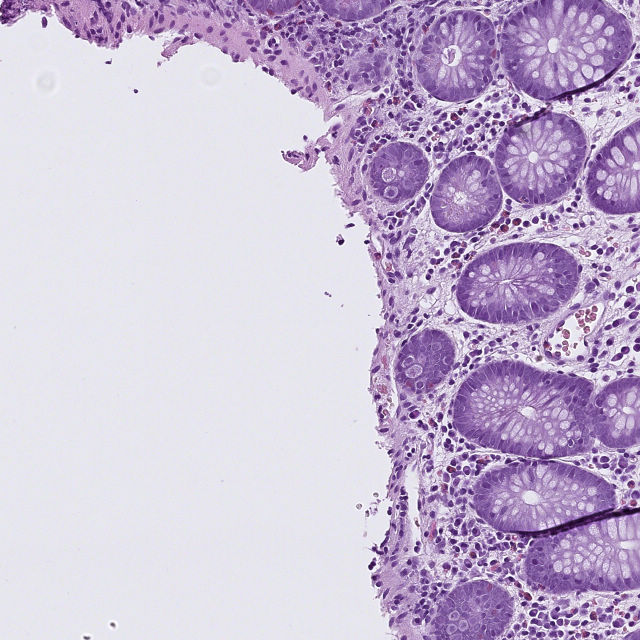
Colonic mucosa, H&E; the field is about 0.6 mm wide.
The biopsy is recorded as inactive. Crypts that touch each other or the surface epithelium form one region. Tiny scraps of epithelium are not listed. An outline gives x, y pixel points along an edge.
Epithelium:
246,0 256,11 271,16 285,13 303,0
317,0 322,9 326,13 333,17 348,22 356,22 370,18 394,5 398,1 398,0
388,49 378,49 355,58 348,66 346,82 348,89 356,93 379,86 394,67 395,59
633,36 624,16 600,0 535,0 514,12 499,35 478,12 458,10 430,30 415,69 422,86 441,101 477,97 493,80 497,39 503,67 517,88 546,102 562,102 608,81 626,62
580,125 548,110 514,120 495,151 497,174 487,159 475,154 453,160 430,198 436,224 455,234 482,228 499,212 503,191 530,207 563,197 578,178 588,149
639,119 617,133 590,165 586,191 591,204 606,214 639,212
410,143 389,145 370,164 367,179 371,190 391,204 414,197 428,177 429,162 423,152
576,258 553,243 514,242 492,248 466,268 456,298 466,314 490,324 518,327 562,309 577,291 581,269
442,330 426,329 401,349 394,371 397,385 406,395 421,397 444,381 450,373 456,358 456,347
474,372 453,402 454,425 482,447 523,458 479,480 474,508 496,530 530,543 528,585 552,595 639,589 639,507 619,508 605,479 559,461 585,453 595,440 613,449 639,443 639,376 594,396 583,377 520,360
511,596 502,587 486,580 458,586 438,608 431,625 431,637 497,639 513,618 515,606
Epithelium makes up about 45% of the tissue, in 11 regions, 6 cut by the border.